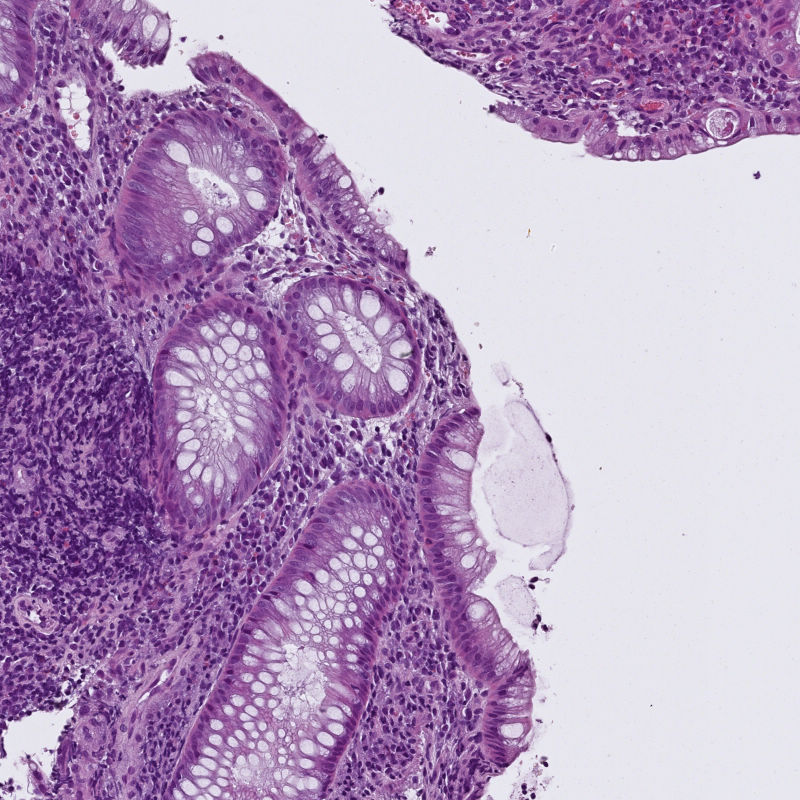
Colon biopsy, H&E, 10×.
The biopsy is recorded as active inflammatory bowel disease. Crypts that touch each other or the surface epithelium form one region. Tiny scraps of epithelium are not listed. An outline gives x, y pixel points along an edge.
Epithelium:
43,0 0,0 0,112 19,106 34,82 32,20
69,0 73,18 98,54 110,43 129,66 144,69 164,62 172,40 167,13 146,0
194,58 189,67 194,78 207,86 230,86 278,127 291,157 275,137 212,110 167,116 137,151 116,208 117,261 127,290 134,296 171,290 186,276 218,268 254,240 276,214 290,162 307,198 336,230 389,269 407,274 408,252 376,219 350,170 327,150 322,136 228,54; excluding 188,169 192,167 214,173 232,188 237,196 237,202 229,202 225,205 205,202 190,181
491,108 498,117 518,124 537,138 569,145 581,142 588,153 608,159 678,159 751,136 799,135 798,110 753,114 724,101 708,105 676,128 648,136 621,135 614,120 603,112 556,120 511,101
597,29 607,35 611,34 633,7 643,0 599,0 592,13
773,0 768,8 768,50 782,71 799,79 799,0
235,299 196,306 167,334 152,371 145,419 155,456 153,477 180,534 207,530 230,516 278,456 287,433 285,366 275,328
290,287 279,326 314,398 366,420 401,411 423,375 419,342 403,307 376,286 345,276 316,275
387,487 350,481 324,497 241,628 161,799 327,799 411,568 406,513; excluding 286,644 293,644 299,651 312,650 324,677 323,698 305,716 296,714 283,698 281,676 288,661
467,400 451,410 425,447 417,494 425,557 443,606 444,624 468,674 486,688 483,747 500,774 528,749 537,685 528,654 502,624 492,602 475,592 497,563 497,555 474,516 473,473 484,428 480,408
Epithelium makes up about 40% of the tissue, in 10 regions, 6 cut by the border.